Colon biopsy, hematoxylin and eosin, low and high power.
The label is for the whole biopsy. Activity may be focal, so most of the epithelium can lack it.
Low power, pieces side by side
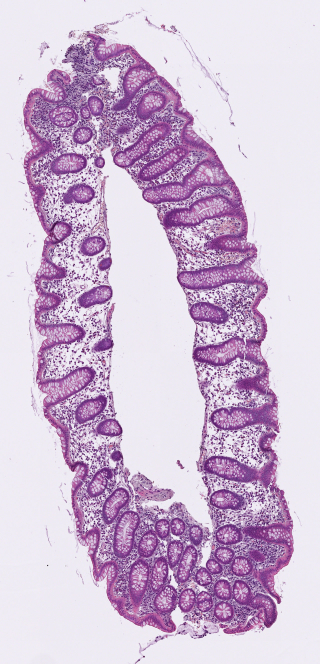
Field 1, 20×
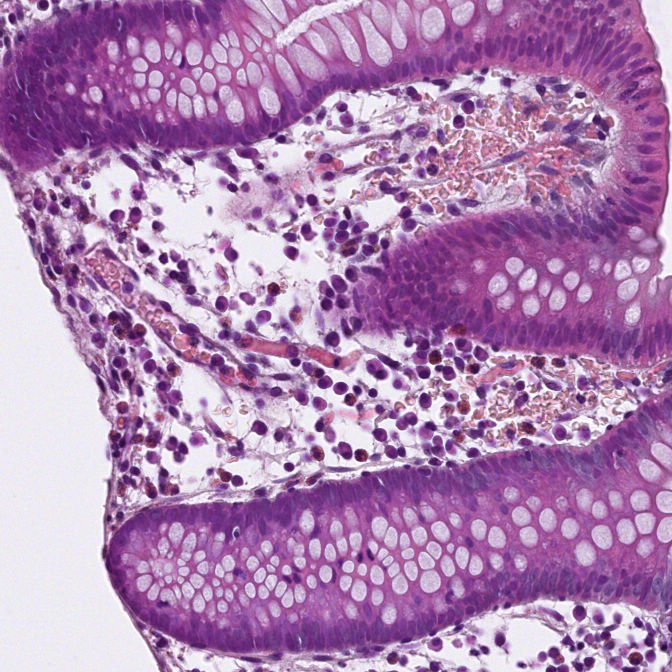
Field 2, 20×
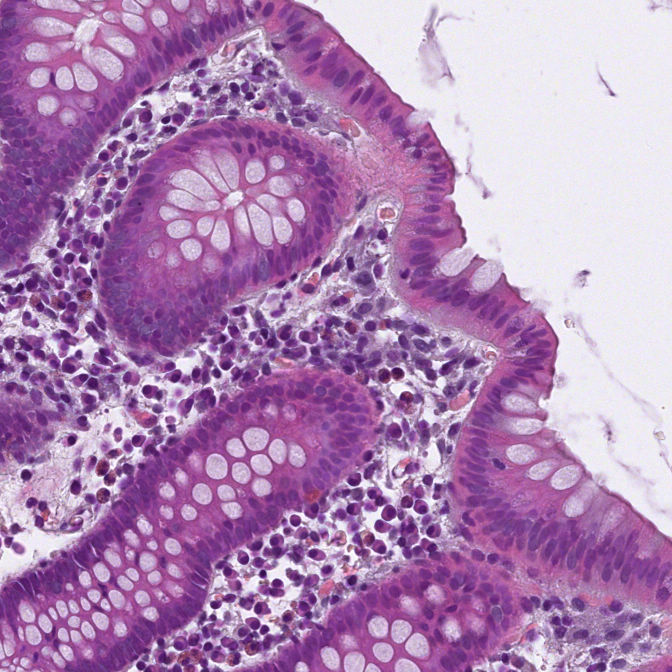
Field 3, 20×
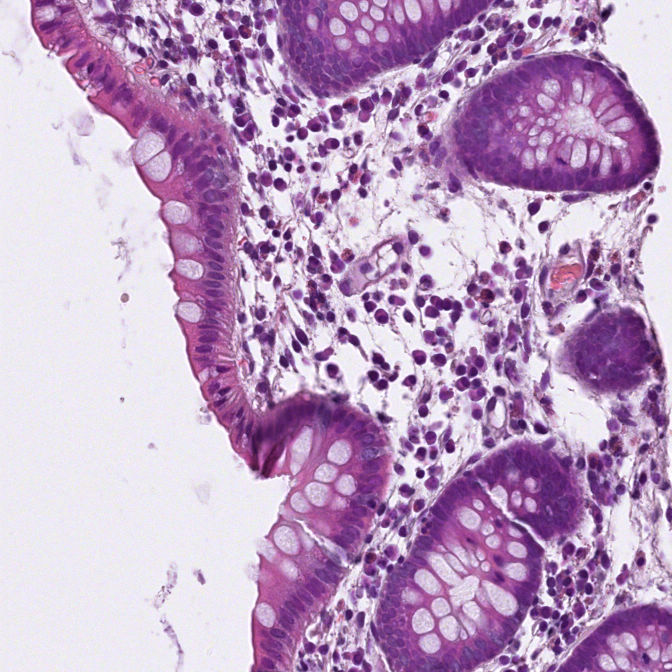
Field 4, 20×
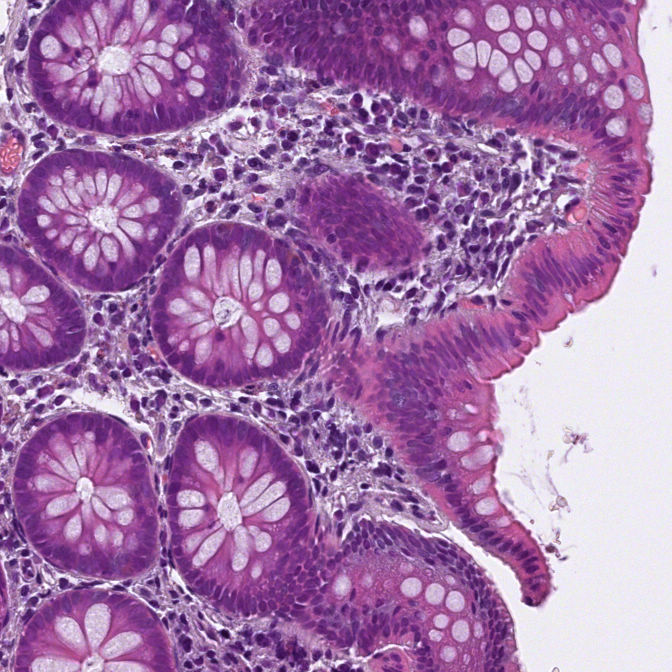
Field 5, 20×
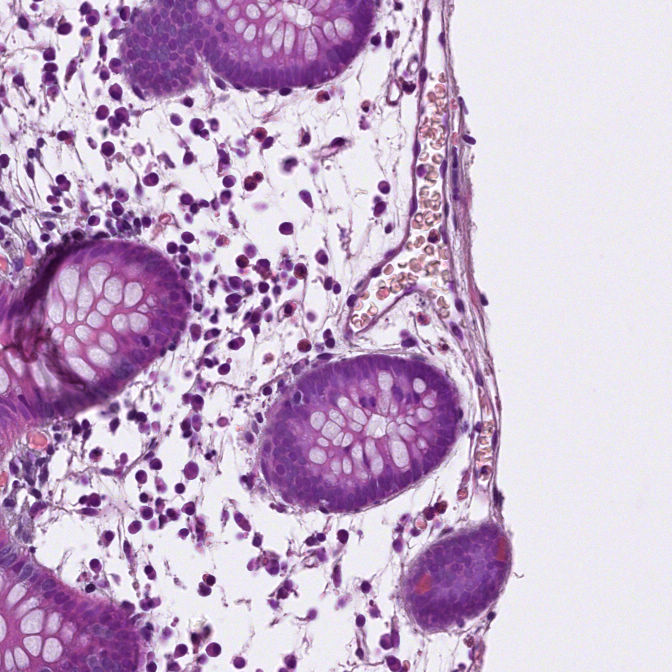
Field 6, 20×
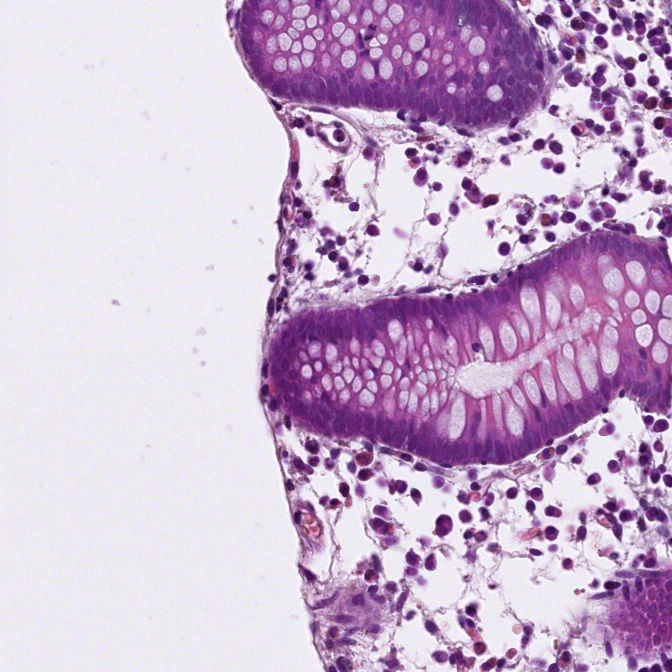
Inactive: the epithelium is free of neutrophils.